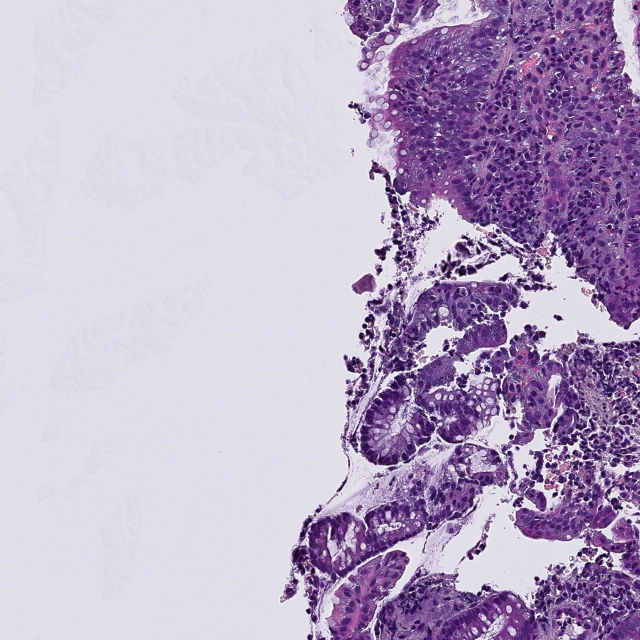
Colonic mucosa, H&E; the field is about 0.6 mm wide.
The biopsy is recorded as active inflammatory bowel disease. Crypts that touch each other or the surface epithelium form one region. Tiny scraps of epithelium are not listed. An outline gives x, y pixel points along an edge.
Epithelium:
359,70 366,71 377,62 380,49 393,45 406,27 413,26 417,14 425,20 432,16 440,5 439,0 380,0 377,16 371,24 364,14 363,0 348,0 346,6 353,18 349,28 367,43 361,51 362,59 357,66
509,0 475,0 480,20 436,27 402,42 390,55 387,90 376,111 379,127 393,135 396,190 417,208 427,208 434,197 446,199 474,225 492,220 477,181 471,136 498,76 502,52 497,38; excluding 445,66 448,75 455,74 457,76 460,87 448,97 445,106 440,109 434,109 426,104 422,104 420,101 420,89 428,72 437,72
606,0 603,20 606,28 606,49 609,56 608,87 612,98 627,113 619,128 618,136 626,171 626,190 629,197 623,246 630,266 633,284 639,292 639,297 639,95 631,89 630,76 623,71 626,63 625,52 619,47 621,42 617,39 618,35 612,20 614,0
503,321 477,324 450,356 399,375 370,403 360,437 361,452 370,462 385,467 405,462 437,433 455,446 452,471 419,499 378,507 363,518 349,512 328,515 313,526 311,562 332,578 347,579 335,594 328,619 330,639 371,639 375,604 389,595 409,562 407,554 394,547 437,529 443,521 461,518 485,487 506,476 494,450 469,442 500,408 503,390 497,377 511,363 501,345 507,337
518,293 508,283 494,281 438,284 418,298 412,323 405,332 396,335 397,340 412,347 432,329 447,326 462,315 471,315 475,307 496,308 514,303
564,363 548,358 531,372 520,391 523,411 514,445 530,443 537,430 550,429 556,436 565,436 578,422 584,400 573,390
611,294 606,299 610,319 625,328 629,327 632,320 639,315 639,301 631,305 621,306 619,300
509,484 510,492 517,496 521,505 516,513 516,524 524,535 553,542 583,539 597,548 618,554 624,567 639,576 639,531 626,520 613,522 617,515 610,506 601,504 606,494 599,484 587,491 575,484 566,485 560,493 561,503 549,507 544,493 535,489 533,478
536,619 519,596 502,592 449,621 437,639 532,639
639,613 625,620 607,639 639,639
Epithelium makes up about 40% of the tissue, in 10 regions, 8 cut by the border.